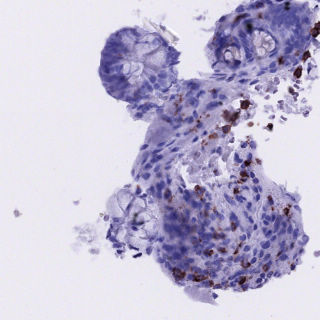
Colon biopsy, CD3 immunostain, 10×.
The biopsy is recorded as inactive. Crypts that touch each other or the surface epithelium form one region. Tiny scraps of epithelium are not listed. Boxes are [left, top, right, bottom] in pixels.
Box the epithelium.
[100, 27, 179, 104]
[208, 3, 310, 71]
[103, 180, 157, 259]
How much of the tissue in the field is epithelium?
About 25%.